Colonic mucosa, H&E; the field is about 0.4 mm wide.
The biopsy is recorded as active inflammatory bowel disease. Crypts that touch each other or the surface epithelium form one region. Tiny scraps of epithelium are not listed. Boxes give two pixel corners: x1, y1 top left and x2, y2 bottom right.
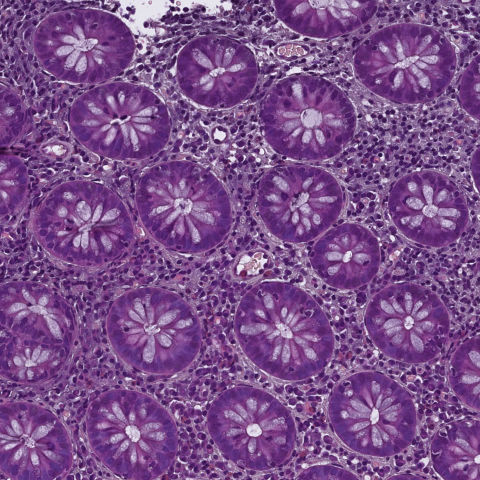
Epithelium:
x1=0 y1=85 x2=33 y2=218
x1=34 y1=10 x2=136 y2=84
x1=70 y1=82 x2=172 y2=161
x1=176 y1=35 x2=259 y2=107
x1=260 y1=74 x2=357 y2=161
x1=274 y1=0 x2=378 y2=39
x1=354 y1=23 x2=456 y2=104
x1=460 y1=56 x2=479 y2=119
x1=34 y1=181 x2=135 y2=267
x1=136 y1=161 x2=233 y2=254
x1=258 y1=165 x2=345 y2=244
x1=311 y1=224 x2=381 y2=290
x1=388 y1=171 x2=468 y2=247
x1=0 y1=281 x2=78 y2=387
x1=107 y1=288 x2=203 y2=375
x1=234 y1=282 x2=335 y2=381
x1=328 y1=372 x2=417 y2=458
x1=365 y1=283 x2=450 y2=364
x1=449 y1=337 x2=479 y2=410
x1=0 y1=402 x2=73 y2=479
x1=87 y1=389 x2=178 y2=479
x1=208 y1=385 x2=297 y2=471
x1=298 y1=465 x2=359 y2=479
x1=431 y1=421 x2=479 y2=479
Epithelium makes up about 50% of the tissue, in 24 regions, 9 cut by the border.